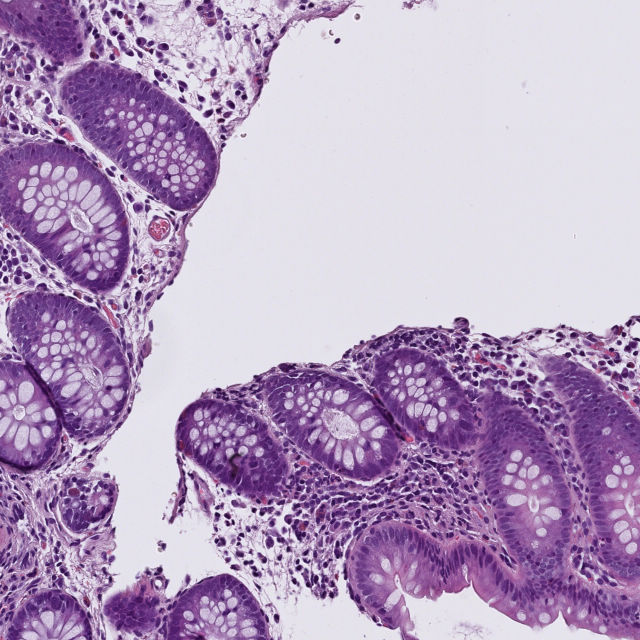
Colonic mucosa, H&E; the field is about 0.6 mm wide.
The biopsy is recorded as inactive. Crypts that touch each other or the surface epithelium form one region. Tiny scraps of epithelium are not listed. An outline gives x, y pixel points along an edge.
Epithelium makes up about 50% of the tissue, in 11 regions, 7 cut by the border.
Epithelium:
0,0 0,27 34,42 59,62 71,62 83,54 84,40 68,0
69,74 60,89 67,113 134,182 180,212 209,194 220,161 187,110 122,65 91,62
0,152 0,212 81,287 95,293 114,289 130,261 131,232 105,174 56,142 22,143
58,293 34,291 8,313 23,360 0,361 0,464 18,473 43,469 64,430 84,442 105,435 130,394 129,365 109,323
265,382 266,404 279,427 310,456 359,481 395,466 401,426 444,448 475,449 516,570 475,541 440,543 396,522 374,527 355,546 351,570 367,608 384,625 402,630 409,623 406,594 436,600 471,587 525,626 543,628 561,616 566,625 598,635 639,639 639,594 589,584 572,569 572,494 546,434 510,398 487,394 478,430 471,403 445,365 410,348 376,361 375,386 383,404 330,372 277,374
546,355 545,376 573,416 599,560 631,588 639,584 639,417 590,370
112,483 104,480 94,483 82,479 75,486 67,486 62,491 60,505 65,525 81,534 101,523 114,510 118,499
181,414 176,427 180,449 216,483 255,501 278,494 289,465 262,419 213,399 200,399
6,635 6,639 94,639 88,612 74,597 56,590 44,591 29,599
146,581 140,581 118,592 107,602 104,612 115,629 137,635 153,626 158,613 158,599
263,609 250,590 234,576 221,574 194,585 179,597 172,608 167,639 270,639